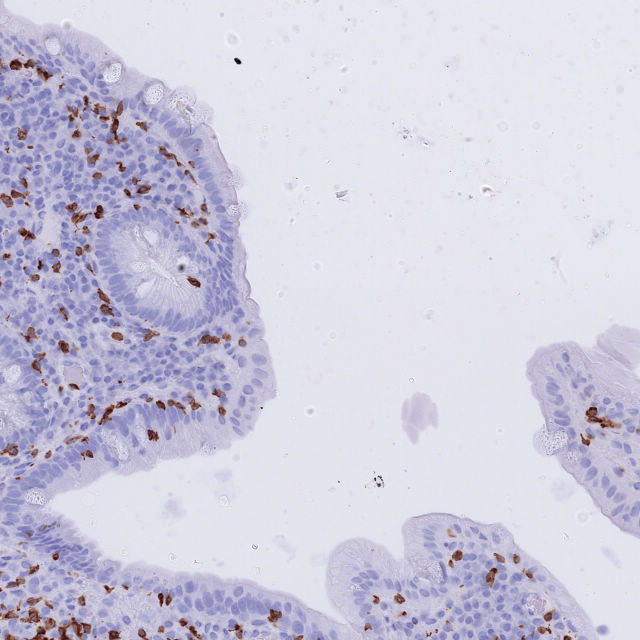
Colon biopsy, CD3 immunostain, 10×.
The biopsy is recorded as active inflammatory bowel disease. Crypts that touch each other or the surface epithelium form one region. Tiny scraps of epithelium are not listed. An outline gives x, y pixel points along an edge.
Epithelium makes up about 50% of the tissue, in 3 regions, 3 cut by the border.
Epithelium:
(0, 0) (0, 49) (8, 49) (55, 76) (75, 73) (109, 109) (131, 110) (148, 118) (195, 175) (211, 215) (210, 229) (203, 239) (167, 210) (135, 203) (114, 211) (96, 226) (93, 254) (105, 290) (136, 321) (172, 335) (190, 335) (216, 323) (226, 326) (234, 334) (242, 381) (238, 392) (220, 405) (136, 403) (104, 418) (90, 433) (9, 484) (0, 499) (0, 534) (30, 551) (65, 582) (84, 579) (102, 588) (118, 588) (174, 617) (204, 615) (242, 622) (262, 618) (280, 624) (298, 639) (387, 639) (379, 610) (384, 598) (428, 602) (441, 599) (455, 586) (443, 549) (444, 540) (452, 537) (487, 544) (508, 558) (522, 577) (565, 615) (567, 630) (575, 639) (606, 636) (607, 626) (595, 627) (586, 612) (575, 607) (574, 597) (523, 550) (500, 522) (484, 523) (448, 512) (415, 515) (401, 528) (404, 551) (398, 560) (385, 547) (362, 537) (341, 542) (328, 557) (325, 586) (332, 605) (349, 621) (349, 629) (343, 632) (338, 621) (299, 598) (249, 579) (174, 572) (138, 563) (125, 565) (105, 557) (70, 520) (49, 508) (56, 495) (86, 487) (107, 473) (147, 471) (160, 460) (187, 458) (203, 450) (214, 452) (228, 447) (235, 438) (243, 438) (254, 428) (255, 416) (275, 391) (274, 371) (260, 306) (251, 297) (246, 276) (248, 254) (239, 232) (244, 216) (237, 197) (239, 183) (223, 159) (214, 130) (198, 113) (196, 98) (128, 67) (96, 37) (69, 23) (38, 26) (16, 16)
(0, 322) (0, 455) (29, 453) (52, 428) (49, 388) (26, 345)
(541, 347) (527, 362) (526, 376) (544, 419) (540, 436) (544, 452) (556, 457) (603, 516) (622, 532) (639, 539) (639, 497) (604, 467) (583, 436) (569, 391) (570, 382) (584, 384) (591, 406) (611, 423) (612, 430) (639, 438) (639, 378) (631, 380) (623, 372) (600, 372) (585, 350) (573, 342)